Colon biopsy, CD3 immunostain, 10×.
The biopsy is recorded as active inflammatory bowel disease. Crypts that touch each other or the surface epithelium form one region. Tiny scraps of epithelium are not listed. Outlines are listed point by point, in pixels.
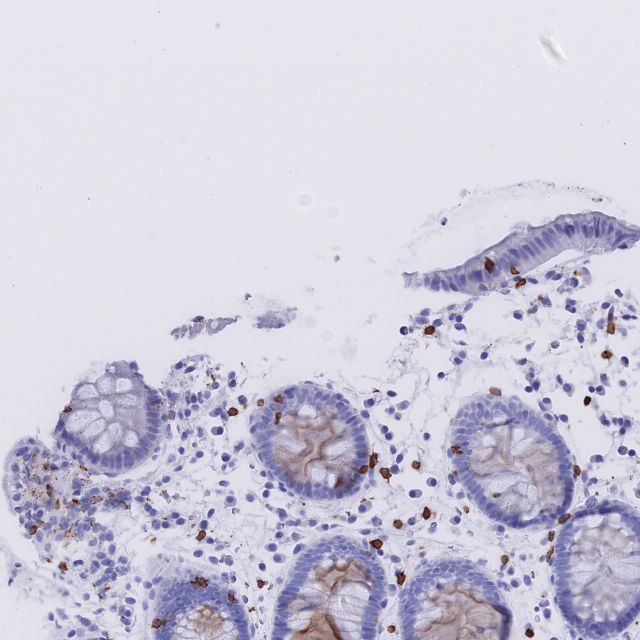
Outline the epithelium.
(639, 226) (601, 211) (561, 214) (547, 223) (514, 231) (458, 266) (406, 273) (404, 285) (412, 290) (482, 297) (568, 250) (601, 254) (629, 250) (639, 241)
(118, 362) (97, 380) (77, 385) (54, 431) (94, 466) (124, 474) (143, 464) (163, 439) (165, 404) (135, 365)
(271, 395) (250, 420) (261, 463) (302, 499) (345, 501) (356, 495) (372, 456) (367, 425) (351, 403) (317, 385) (293, 385)
(471, 397) (450, 422) (454, 476) (490, 519) (518, 530) (553, 527) (575, 489) (572, 454) (556, 426) (497, 390)
(623, 502) (591, 503) (572, 514) (551, 557) (559, 610) (591, 639) (620, 633) (639, 616) (639, 515)
(155, 582) (154, 639) (252, 639) (242, 603) (200, 572) (175, 572)
(375, 552) (342, 534) (305, 548) (276, 601) (271, 639) (375, 639) (388, 586)
(400, 594) (402, 639) (510, 639) (512, 614) (479, 561) (440, 556) (422, 566)
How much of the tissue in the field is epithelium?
About 45%.